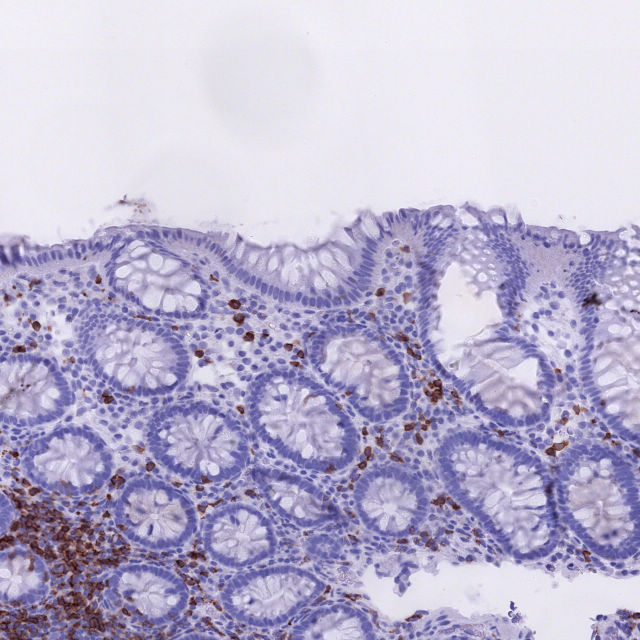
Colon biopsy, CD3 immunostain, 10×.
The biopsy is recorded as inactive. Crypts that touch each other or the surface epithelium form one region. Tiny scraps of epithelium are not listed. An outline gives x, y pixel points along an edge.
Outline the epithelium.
(639, 445) (639, 226) (632, 222) (577, 232) (526, 223) (516, 208) (484, 210) (467, 200) (381, 214) (367, 209) (305, 246) (287, 240) (262, 245) (227, 230) (137, 224) (50, 245) (22, 236) (0, 240) (0, 287) (13, 275) (97, 262) (122, 298) (179, 321) (198, 320) (209, 301) (208, 283) (182, 255) (186, 249) (270, 301) (329, 309) (368, 297) (385, 248) (405, 241) (413, 252) (418, 336) (427, 358) (480, 413) (514, 428) (544, 421) (554, 403) (550, 362) (524, 332) (531, 296) (552, 279) (577, 322) (584, 393) (612, 430); excluding (506, 371) (516, 367) (525, 360) (536, 360) (536, 380) (533, 387) (523, 382) (517, 382) (514, 378) (509, 376); excluding (456, 262) (470, 278) (470, 284) (477, 288) (473, 294) (476, 298) (480, 298) (485, 291) (495, 294) (501, 319) (494, 320) (485, 328) (490, 331) (488, 337) (475, 338) (471, 342) (463, 343) (460, 346) (463, 350) (459, 357) (451, 356) (441, 361) (439, 355) (445, 351) (443, 340) (433, 338) (435, 331) (441, 331) (442, 313) (438, 291) (447, 268) (452, 262)
(0, 355) (0, 424) (20, 428) (44, 425) (61, 417) (71, 406) (72, 391) (54, 361) (37, 353)
(77, 311) (72, 333) (84, 362) (119, 392) (158, 396) (186, 381) (192, 357) (175, 332) (101, 306)
(259, 375) (248, 389) (247, 414) (260, 438) (278, 454) (322, 473) (341, 470) (356, 459) (358, 431) (317, 381) (287, 367)
(320, 330) (309, 346) (310, 362) (359, 415) (384, 423) (405, 410) (410, 379) (402, 356) (384, 335) (354, 321)
(28, 447) (23, 459) (28, 478) (43, 489) (66, 496) (99, 490) (114, 466) (104, 440) (94, 431) (77, 425) (58, 428)
(133, 480) (113, 511) (128, 539) (153, 550) (183, 545) (196, 525) (192, 501) (161, 481) (147, 477)
(157, 411) (147, 423) (146, 440) (167, 470) (199, 483) (219, 483) (242, 471) (249, 456) (248, 437) (229, 415) (203, 401)
(248, 504) (228, 505) (214, 511) (206, 520) (204, 547) (222, 565) (242, 568) (267, 559) (275, 552) (277, 541) (270, 521)
(256, 472) (254, 481) (263, 498) (285, 520) (300, 528) (316, 528) (338, 517) (337, 507) (306, 479) (271, 468)
(382, 465) (367, 471) (353, 486) (352, 505) (371, 532) (391, 539) (408, 537) (426, 518) (429, 499) (425, 487) (405, 469)
(438, 446) (436, 466) (449, 494) (517, 561) (550, 554) (561, 523) (605, 559) (624, 560) (638, 551) (638, 481) (632, 466) (605, 445) (574, 444) (551, 467) (472, 429) (453, 431)
(15, 549) (0, 553) (0, 601) (20, 607) (35, 603) (46, 594) (49, 575) (40, 558) (28, 550)
(108, 579) (108, 600) (143, 627) (152, 628) (174, 620) (188, 601) (183, 580) (164, 568) (129, 564)
(324, 584) (304, 568) (279, 565) (237, 575) (222, 591) (220, 599) (225, 610) (239, 622) (256, 628) (273, 628) (286, 623) (318, 598)
(372, 623) (361, 609) (337, 603) (319, 608) (294, 624) (288, 639) (326, 639) (324, 635) (334, 631) (340, 634) (339, 639) (377, 639)
(307, 542) (307, 553) (318, 561) (328, 562) (335, 560) (342, 551) (341, 542) (329, 535) (317, 535)
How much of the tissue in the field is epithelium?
About 60%.